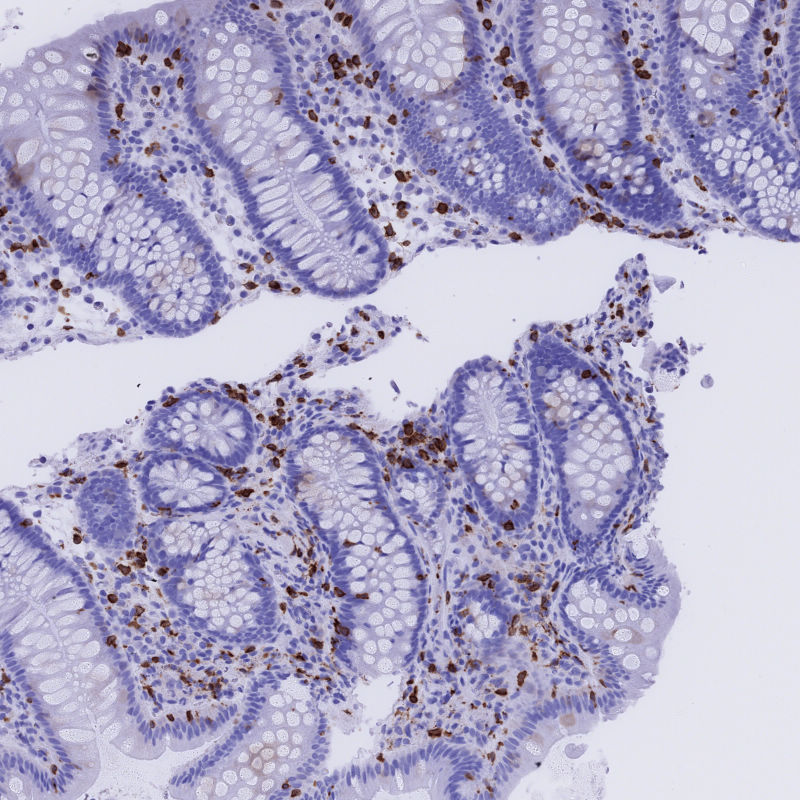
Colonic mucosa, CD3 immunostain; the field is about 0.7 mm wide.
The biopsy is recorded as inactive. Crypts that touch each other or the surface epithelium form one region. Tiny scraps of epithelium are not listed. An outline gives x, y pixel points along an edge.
Epithelium:
0,71 0,167 16,211 66,266 169,339 217,322 227,279 196,215 124,152 113,83 132,57 174,73 184,116 251,233 299,285 349,301 387,277 394,232 302,111 275,16 287,8 332,13 411,164 474,214 536,246 588,215 490,87 475,0 167,0
516,0 516,51 534,115 572,175 629,220 682,228 684,202 645,134 626,0
653,0 666,121 688,165 753,232 798,244 799,156 762,103 769,0
791,0 783,37 783,52 787,71 787,103 793,131 799,140 799,0
0,258 0,327 10,320 20,305 20,301 13,290 13,283 8,273 8,267
471,360 451,384 449,431 456,458 489,518 519,530 539,505 536,427 515,377 495,360
547,337 528,353 531,397 553,453 562,528 577,555 599,554 631,500 640,446 602,377 568,346
0,799 78,799 99,780 102,755 111,749 137,761 200,750 172,770 166,790 173,799 375,799 382,791 508,799 559,741 615,720 654,684 683,586 651,535 642,538 643,548 623,539 628,580 586,565 573,573 557,605 563,628 591,662 593,683 549,690 528,672 515,714 491,752 430,739 330,770 333,714 324,703 342,694 333,686 318,693 293,668 258,675 239,701 154,715 91,582 16,503 0,496 0,660 52,753 42,763 17,748 1,750
104,468 81,489 76,499 77,520 98,549 118,553 131,540 139,511 128,477 115,468
182,392 151,414 142,434 153,453 138,487 160,515 145,533 149,561 193,630 227,645 267,645 285,626 279,593 240,524 221,514 230,489 212,467 234,469 251,458 255,418 218,390
327,422 293,442 283,471 289,498 327,548 337,601 332,652 355,689 415,671 430,580 398,513 433,529 449,491 432,467 411,460 390,479 390,497 372,442 352,424
471,587 460,593 448,621 458,639 486,667 504,661 513,646 515,613 500,593 483,586
Epithelium makes up about 65% of the tissue, in 12 regions, 6 cut by the border.